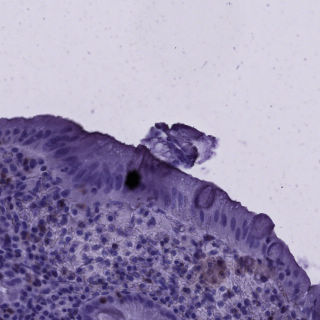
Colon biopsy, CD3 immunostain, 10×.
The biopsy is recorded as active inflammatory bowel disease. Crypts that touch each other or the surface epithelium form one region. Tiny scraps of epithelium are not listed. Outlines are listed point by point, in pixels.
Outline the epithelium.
(0, 118) (0, 145) (43, 154) (58, 183) (84, 205) (147, 202) (168, 207) (199, 230) (255, 255) (285, 299) (306, 319) (319, 319) (319, 282) (310, 281) (271, 217) (191, 173) (216, 156) (217, 138) (183, 123) (160, 122) (135, 146) (52, 114)
(178, 319) (140, 294) (109, 295) (87, 304) (79, 312) (79, 319)
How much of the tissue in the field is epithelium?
About 40%.